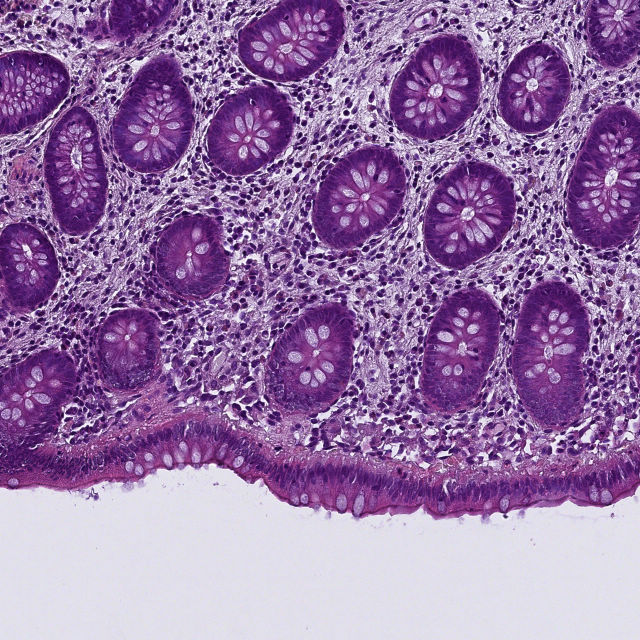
Colon biopsy, H&E, 10×.
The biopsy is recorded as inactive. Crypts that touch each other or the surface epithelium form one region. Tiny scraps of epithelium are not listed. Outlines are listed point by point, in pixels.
Epithelium:
62,62 32,51 0,56 0,136 33,127 59,106 71,84
74,106 51,131 44,177 56,219 66,231 79,235 101,219 109,180 98,125 88,111
85,31 95,39 131,40 160,27 178,0 112,0 109,19 89,22
167,56 153,58 140,70 111,126 122,161 143,173 174,165 194,131 194,102 179,64
272,88 254,86 242,90 213,120 207,132 208,153 229,174 253,173 287,148 295,118 286,98
337,0 286,0 239,36 241,60 249,70 270,80 288,83 307,78 337,54 343,40 345,16
460,37 443,35 427,42 392,87 391,115 398,128 412,137 444,137 461,127 478,106 481,70 473,48
545,43 520,52 506,69 499,88 502,117 522,133 533,134 551,126 562,114 571,94 569,70 559,53
620,106 594,122 569,176 566,199 575,236 603,249 629,239 639,224 639,116
592,0 586,18 589,44 602,65 612,69 623,67 639,52 639,0
26,222 9,225 0,238 4,294 21,312 46,301 61,274 55,250 46,236
193,215 168,227 152,253 157,273 168,290 200,300 217,291 225,281 229,256 223,246 219,224 205,215
393,151 366,146 343,158 329,173 313,212 314,227 325,243 337,249 355,246 378,234 397,215 407,192 407,177
491,164 463,162 440,181 424,216 424,244 446,267 461,269 491,253 511,229 515,192 506,175
0,377 0,488 74,492 100,483 136,482 159,469 197,470 214,464 250,484 259,482 295,508 324,508 357,518 421,509 443,519 552,508 568,501 601,509 639,487 639,441 578,469 542,464 500,474 428,472 389,457 375,466 342,454 276,453 222,417 189,411 114,441 69,447 57,444 54,435 78,381 71,358 45,349
143,309 115,312 96,335 94,363 108,387 122,394 147,390 162,369 157,321
345,306 331,303 310,309 274,345 264,383 283,414 298,417 322,409 347,386 356,329
479,290 461,291 450,298 432,322 425,342 421,391 431,406 444,414 467,407 476,397 499,346 498,309 490,296
547,281 529,294 523,306 510,366 532,418 543,427 560,430 583,407 583,357 591,327 577,293 560,281
Epithelium makes up about 45% of the tissue, in 19 regions, 7 cut by the border.